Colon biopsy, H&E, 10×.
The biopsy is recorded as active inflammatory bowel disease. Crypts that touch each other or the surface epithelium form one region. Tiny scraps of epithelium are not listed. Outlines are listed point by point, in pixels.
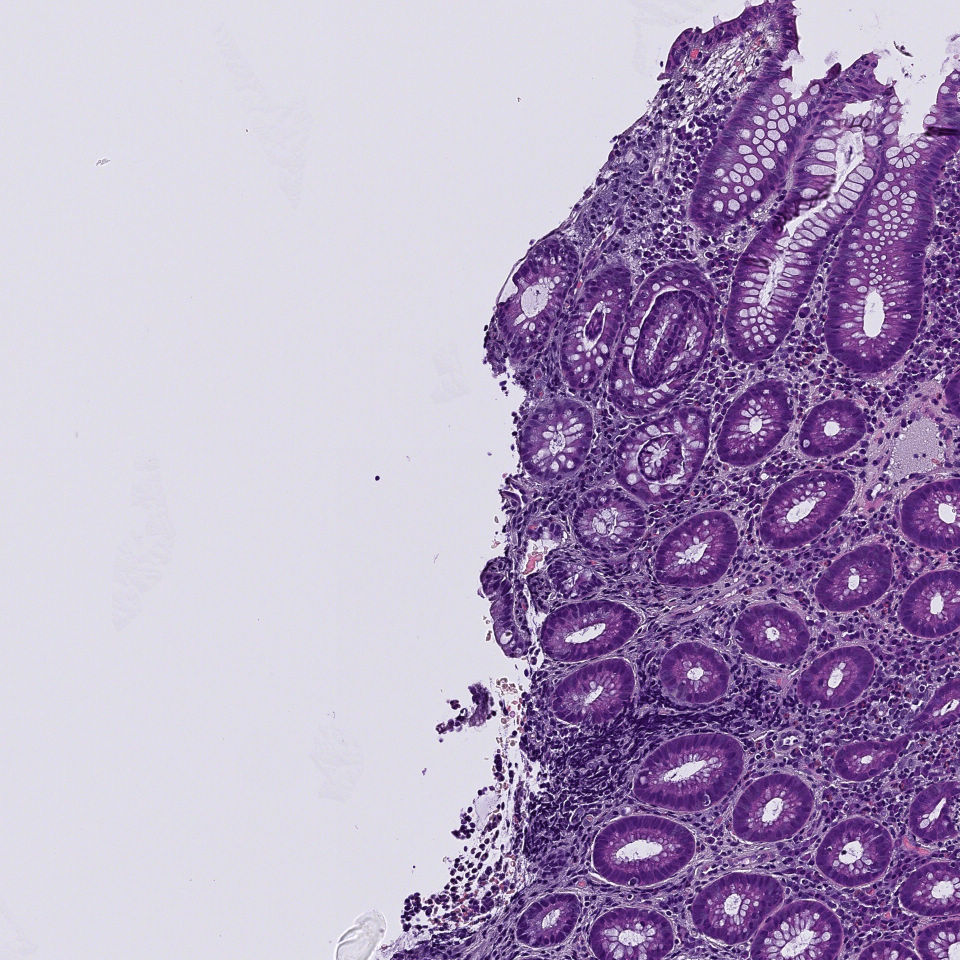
Epithelium makes up about 50% of the tissue, in 34 regions, 10 cut by the border.
Epithelium:
687,29 659,80 691,49 708,52 763,20 775,24 758,76 704,162 689,209 694,224 712,235 726,232 772,196 796,160 788,197 733,278 724,320 733,354 751,363 782,344 823,252 843,231 827,282 825,340 857,373 891,368 923,317 933,192 959,150 959,52 923,131 904,145 902,105 876,78 876,54 845,70 835,64 798,97 784,85 793,79 788,62 799,47 796,0 766,0 710,30; excluding 876,292 881,298 884,318 879,333 872,337 865,332 864,318 867,297 870,293; excluding 862,156 863,157 862,160 846,176 844,181 834,194 835,195 834,199 831,202 828,202 827,205 823,207 820,212 814,212 813,213 814,215 811,218 808,217 804,219 800,225 796,227 791,236 789,234 787,228 785,227 785,225 792,219 798,217 804,211 807,211 811,208 813,208 817,204 818,200 820,201 828,197 830,188 835,184 837,178 836,153 839,151 844,154 844,162 847,165 849,165 855,156
565,241 546,239 513,276 513,292 497,305 501,338 520,364 528,364 547,343 572,284 579,257
613,263 576,301 560,340 560,362 578,390 607,370 614,404 647,417 621,441 613,466 626,490 653,505 689,487 709,450 707,412 694,406 663,410 687,388 709,352 716,298 705,274 676,263 657,270 632,299 630,271
779,381 764,380 733,403 717,441 723,460 739,467 766,457 787,434 793,409
959,371 949,382 945,390 947,405 953,414 959,419
577,402 558,400 540,406 518,440 521,464 541,482 557,482 573,474 591,446 593,418
596,489 581,501 572,520 572,530 578,542 596,558 617,558 629,552 644,534 644,510 618,490
732,519 723,512 708,511 689,519 668,535 658,549 655,575 659,581 670,587 691,589 719,580 729,567 738,544 738,530
854,484 843,473 826,470 804,473 785,483 765,507 760,523 763,540 779,550 811,541 844,511 855,492
854,402 833,399 810,412 799,434 799,445 804,454 817,459 829,458 849,450 862,438 865,416
959,478 931,482 904,500 901,526 910,539 932,550 959,548
496,557 488,564 480,581 490,602 495,640 507,655 517,657 524,647 524,641 513,613 514,595 508,581 509,566 503,558
527,529 527,535 532,540 540,539 553,541 556,543 563,542 564,529 560,524 553,520 542,519 539,521 534,521
640,618 618,602 590,600 570,603 545,620 540,644 553,660 586,660 624,645 638,628
548,569 548,573 557,587 569,596 589,593 601,584 597,570 588,566 581,566 574,561 557,559
739,618 735,630 741,645 756,658 789,663 802,655 810,642 810,634 799,615 777,604 760,604
888,550 878,544 862,546 836,561 816,587 819,602 838,613 875,602 891,581 893,566
959,571 931,572 906,593 900,604 899,620 910,632 932,639 959,627
479,682 468,686 472,700 477,704 475,711 467,719 469,726 479,726 491,716 487,705 488,693
629,665 620,660 605,660 584,666 567,677 553,694 555,714 564,721 584,726 612,719 630,703 634,677
742,750 735,740 717,733 675,739 646,760 634,791 642,801 670,810 702,810 735,785 744,766
664,659 660,671 661,680 669,692 678,699 692,704 703,704 725,692 729,681 729,670 716,652 701,643 683,643 673,649
874,660 857,646 833,650 802,674 798,683 799,695 803,701 822,709 847,705 869,685
907,741 899,738 894,741 867,740 853,743 838,753 834,760 834,769 849,781 860,782 870,779 895,764 903,753
959,680 942,686 921,710 914,723 918,730 935,733 959,721
578,900 571,894 554,894 540,899 517,923 519,939 534,948 547,948 564,942 578,920
694,839 686,828 664,818 645,815 623,818 597,838 593,849 594,865 606,879 621,885 655,884 671,877 689,862 694,854; excluding 618,855 618,852 621,849 637,841 643,841 650,844 659,845 661,847 659,852 650,854 642,858 636,854 631,859 627,856 622,857
692,907 696,927 727,944 741,943 758,930 752,959 836,959 842,945 837,917 813,901 789,905 760,929 783,898 778,882 767,875 732,873 709,885
809,788 799,778 785,773 769,775 755,782 740,798 733,812 735,833 745,841 758,844 792,836 806,823 813,808
863,818 836,826 817,851 816,862 822,872 847,887 874,881 891,859 892,840 888,832
903,885 900,898 907,909 925,917 959,914 958,865 933,863 913,873
954,782 932,785 913,802 909,823 914,833 925,842 939,842 955,833 954,808 959,788
589,934 589,944 600,959 662,959 674,944 669,921 641,908 615,909 602,916
959,920 927,927 918,938 917,953 895,940 882,940 867,948 859,959 953,959 950,947 956,950 959,945